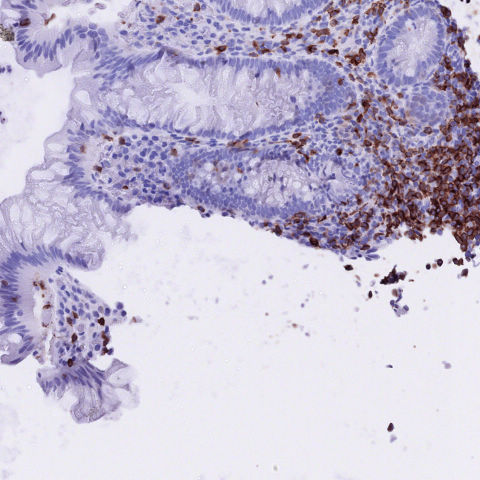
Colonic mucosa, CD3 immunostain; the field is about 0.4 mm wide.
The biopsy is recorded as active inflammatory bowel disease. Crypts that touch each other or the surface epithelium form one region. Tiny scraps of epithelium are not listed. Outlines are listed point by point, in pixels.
Epithelium makes up about 50% of the tissue, in 6 regions, 2 cut by the border.
Epithelium:
2,362 15,366 30,355 44,363 34,314 40,277 61,265 92,270 106,254 99,234 115,239 131,228 131,205 91,177 97,143 127,130 254,140 353,108 357,95 348,79 318,59 194,58 167,47 136,53 94,22 45,29 51,8 94,0 3,0 0,37 19,65 41,75 68,66 84,74 74,80 64,127 45,141 43,161 27,174 23,191 0,205; excluding 185,70 195,73 197,75 197,83 203,86 211,96 215,98 220,93 223,94 223,100 216,105 210,105 206,112 198,107 196,109 196,118 194,120 187,115 184,108 179,106 177,108 175,107 178,104 178,100 173,86 185,82 183,77 183,72
199,0 214,5 225,17 257,28 290,24 330,0
434,7 421,5 407,10 381,38 376,53 376,69 390,85 405,87 415,84 426,77 444,56 447,27
427,88 417,93 411,99 409,111 416,119 435,125 445,117 447,102 442,94
170,172 187,202 266,222 329,206 353,208 369,191 362,168 344,156 275,146 200,149 183,155
118,361 106,369 86,360 65,370 49,367 37,374 37,383 47,397 62,399 69,392 76,399 71,408 76,421 96,421 119,406 119,386 112,380 120,366